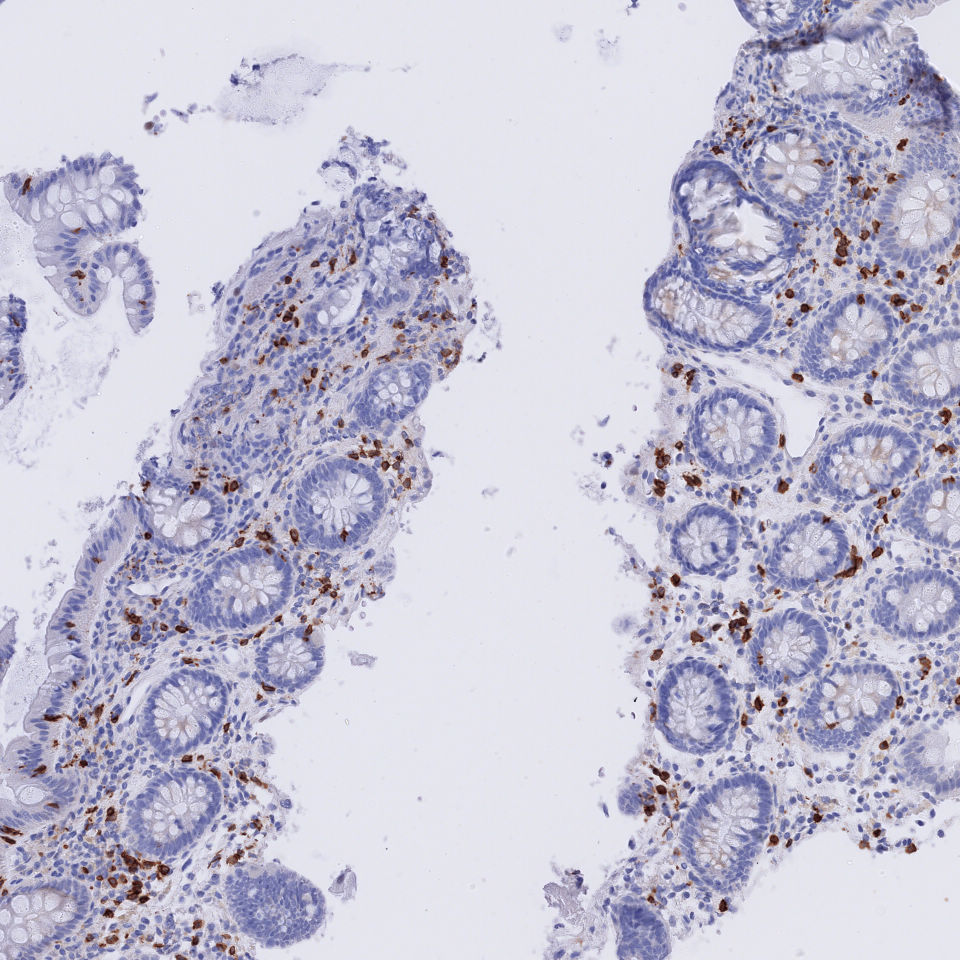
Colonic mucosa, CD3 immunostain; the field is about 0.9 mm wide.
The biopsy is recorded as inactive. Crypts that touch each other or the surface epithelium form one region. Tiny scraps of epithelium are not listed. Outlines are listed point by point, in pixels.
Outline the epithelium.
733,1 752,27 763,33 781,34 792,30 815,0
871,0 857,19 823,24 782,47 771,74 789,99 832,107 892,140 895,168 872,228 883,257 915,271 959,241 959,95 927,66 904,22 951,0; excluding 830,40 842,42 845,45 844,57 839,62 839,72 832,73 829,70 825,70 821,66 822,63 830,61 832,59 833,51 828,48 828,42
2,175 10,208 33,229 35,260 50,272 46,281 66,307 90,319 117,277 135,335 147,330 155,311 154,272 136,244 115,240 135,228 143,212 135,167 104,152 81,155 44,174
424,209 384,189 356,200 353,219 365,243 363,259 304,309 301,323 310,335 336,337 403,308 420,282 447,272 457,251
696,160 672,184 687,242 647,281 643,308 652,325 690,345 737,352 778,323 762,297 790,268 802,234 728,165; excluding 727,210 729,208 739,209 743,203 746,202 754,213 763,217 769,222 767,228 770,233 766,239 774,245 774,248 772,250 767,250 755,245 750,241 742,241 739,239 732,245 720,245 717,243 716,239 725,234 738,235 742,231 742,224 740,220 732,211 728,212
767,135 761,141 752,175 762,194 801,219 822,212 836,180 836,166 828,146 803,128
14,294 0,296 0,412 26,390 30,381 23,349 29,321 27,303
430,368 423,363 385,363 377,367 351,401 351,429 395,431 428,397 433,383
870,293 851,293 836,302 805,335 799,365 812,380 824,386 845,384 888,353 897,323 889,307
959,330 943,330 909,344 891,369 890,383 899,399 913,407 937,409 959,398
157,459 142,463 139,492 122,496 83,545 73,584 45,629 48,673 22,719 23,733 5,746 0,738 0,788 13,795 0,795 0,959 45,959 91,910 92,893 77,880 11,888 6,869 18,839 57,821 78,800 79,782 55,768 54,754 71,701 91,676 89,635 106,575 136,537 186,558 209,549 228,526 227,504 214,490
369,465 339,457 318,463 296,485 292,514 304,540 320,549 347,550 375,530 388,495
719,506 698,506 677,521 670,532 671,553 688,574 715,572 738,548 736,518
720,388 693,408 689,430 704,464 721,476 736,479 769,459 777,444 778,423 759,398 738,388
840,523 817,511 787,522 767,557 771,581 781,588 802,591 832,578 849,551 849,538
920,452 913,439 895,426 879,422 854,425 823,450 813,468 812,485 817,492 839,501 867,500 903,479 916,465
921,483 899,510 903,527 916,539 959,551 959,478 933,478
12,621 0,630 0,692 4,679 16,655 15,646 19,640 16,635 16,626
288,558 261,544 223,557 191,591 187,616 203,631 244,630 268,621 284,609 293,591
307,626 284,630 258,651 255,666 261,678 289,692 305,689 325,665 324,639
806,612 783,610 759,620 753,628 748,664 762,686 772,691 791,687 824,664 829,639 820,621
959,583 936,569 900,572 882,588 873,619 893,640 916,642 944,635 959,624
217,674 182,669 166,677 145,699 139,735 165,757 196,750 216,732 230,704 227,683
685,660 660,683 653,718 673,748 704,756 727,745 734,721 734,691 714,664
893,671 872,662 836,665 813,685 799,710 802,741 833,753 863,747 899,706 900,685
937,721 922,727 908,739 900,752 901,766 917,786 938,797 959,794 959,760 950,768 940,759 934,762 928,759 931,749 942,746 940,742 933,741 943,724
212,778 183,769 167,771 148,783 130,808 129,840 136,854 172,857 202,837 222,807 221,788
227,875 225,897 235,921 268,947 307,939 325,921 325,898 293,871 251,864
649,782 636,782 627,785 617,799 619,809 629,816 638,816 649,808 655,799 654,788
755,772 743,771 715,783 698,797 680,825 679,850 704,882 724,895 744,889 769,832 773,789
618,897 611,906 617,931 618,959 668,959 671,938 667,923 656,905 638,896
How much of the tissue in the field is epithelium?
About 45%.